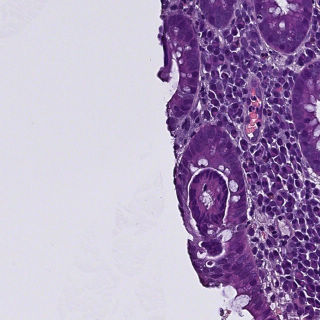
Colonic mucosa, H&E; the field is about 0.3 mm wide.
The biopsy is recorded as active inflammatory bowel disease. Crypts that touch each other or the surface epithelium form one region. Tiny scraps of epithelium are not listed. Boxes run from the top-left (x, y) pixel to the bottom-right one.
Epithelium:
(157, 14) to (200, 130)
(173, 125) to (280, 319)
(198, 0) to (237, 26)
(253, 0) to (312, 53)
(291, 62) to (319, 175)
Epithelium makes up about 40% of the tissue, in 5 regions, 4 cut by the border.